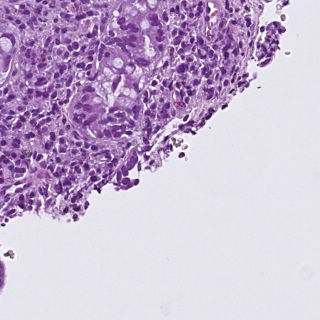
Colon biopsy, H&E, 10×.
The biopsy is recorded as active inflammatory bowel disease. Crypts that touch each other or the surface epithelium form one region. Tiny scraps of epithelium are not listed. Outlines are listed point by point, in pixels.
Epithelium:
5,26 0,26 0,85 19,49 17,38
165,0 121,0 116,25 98,53 98,64 69,109 81,131 116,135 118,124 139,116 142,81 150,76 166,47 162,24
Epithelium makes up about 20% of the tissue, in 2 regions, 2 cut by the border.